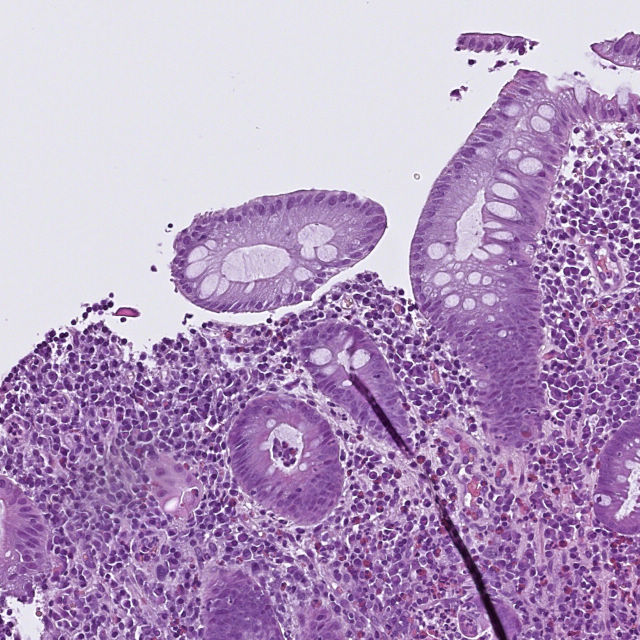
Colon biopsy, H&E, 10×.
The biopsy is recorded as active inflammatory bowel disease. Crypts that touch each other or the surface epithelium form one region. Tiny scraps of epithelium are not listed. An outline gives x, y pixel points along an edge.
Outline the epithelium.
(525, 68) (435, 181) (409, 253) (422, 313) (468, 365) (489, 435) (510, 450) (532, 440) (544, 419) (545, 333) (533, 262) (572, 130) (588, 122) (639, 125) (639, 96) (550, 90) (546, 74); excluding (483, 192) (484, 204) (481, 209) (483, 234) (477, 249) (485, 257) (481, 258) (471, 254) (465, 259) (459, 259) (457, 257) (458, 223) (473, 204) (478, 193)
(456, 48) (458, 51) (468, 50) (476, 53) (482, 51) (489, 53) (493, 51) (497, 55) (504, 48) (511, 54) (516, 52) (521, 56) (526, 52) (528, 42) (522, 36) (503, 33) (469, 32) (464, 33) (459, 38)
(639, 71) (639, 34) (628, 33) (622, 37) (590, 45) (592, 52) (599, 58) (618, 67)
(386, 214) (348, 192) (263, 196) (198, 216) (174, 242) (171, 273) (190, 302) (214, 313) (297, 305) (375, 248); excluding (225, 269) (227, 257) (231, 253) (252, 246) (277, 248) (291, 260) (288, 266) (268, 279) (233, 280)
(307, 332) (299, 354) (315, 387) (371, 438) (403, 445) (410, 433) (407, 406) (375, 342) (346, 322) (325, 322)
(0, 475) (0, 588) (20, 585) (42, 570) (48, 531) (31, 500)
(163, 463) (155, 471) (155, 494) (168, 515) (188, 517) (200, 500) (198, 482) (182, 465)
(262, 397) (241, 413) (230, 431) (231, 469) (244, 491) (264, 508) (302, 525) (314, 524) (332, 512) (343, 491) (339, 442) (328, 421) (306, 403) (278, 394); excluding (281, 427) (294, 429) (300, 435) (302, 443) (300, 457) (289, 472) (284, 471) (274, 462) (270, 448) (271, 436)
(639, 412) (606, 446) (597, 464) (593, 503) (596, 517) (606, 528) (629, 536) (639, 533) (639, 494) (629, 513) (619, 518) (617, 514) (629, 495) (632, 466) (639, 464)
(210, 581) (205, 595) (205, 639) (283, 639) (269, 597) (247, 574) (222, 570)
(307, 610) (302, 639) (345, 639) (340, 621) (326, 607) (311, 606)
(458, 608) (458, 625) (467, 637) (488, 632) (489, 639) (519, 639) (523, 632) (518, 614) (502, 600) (473, 596)
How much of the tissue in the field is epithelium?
About 35%.